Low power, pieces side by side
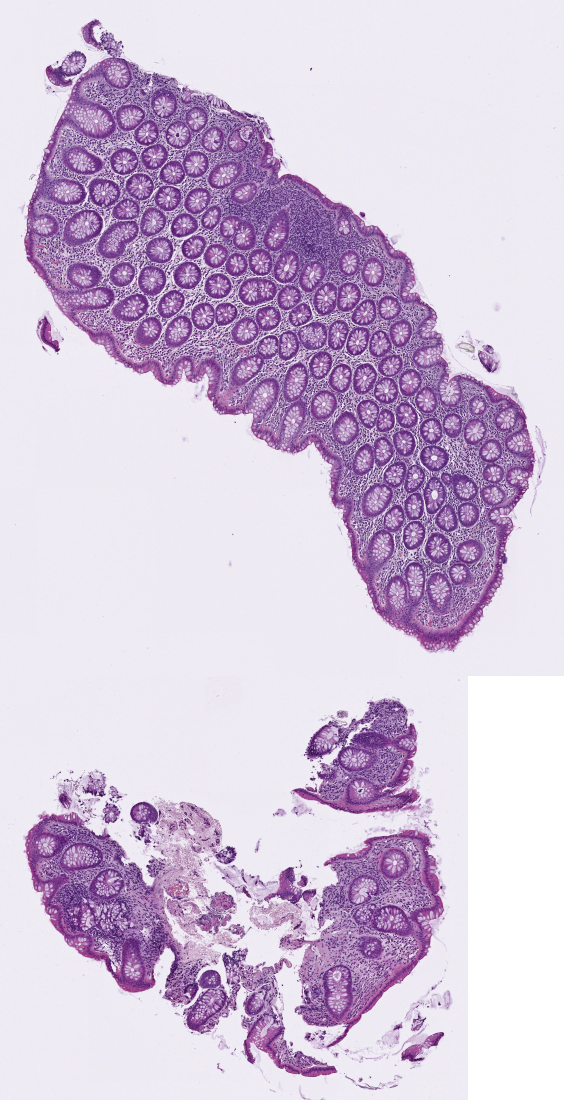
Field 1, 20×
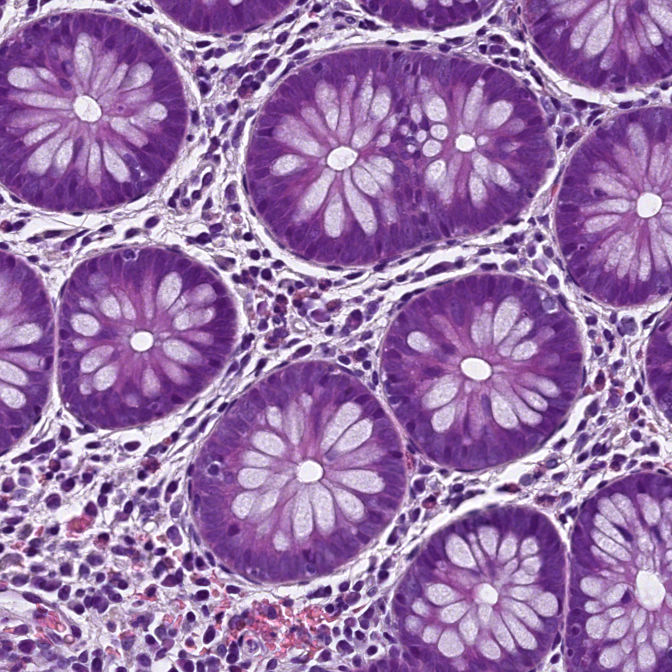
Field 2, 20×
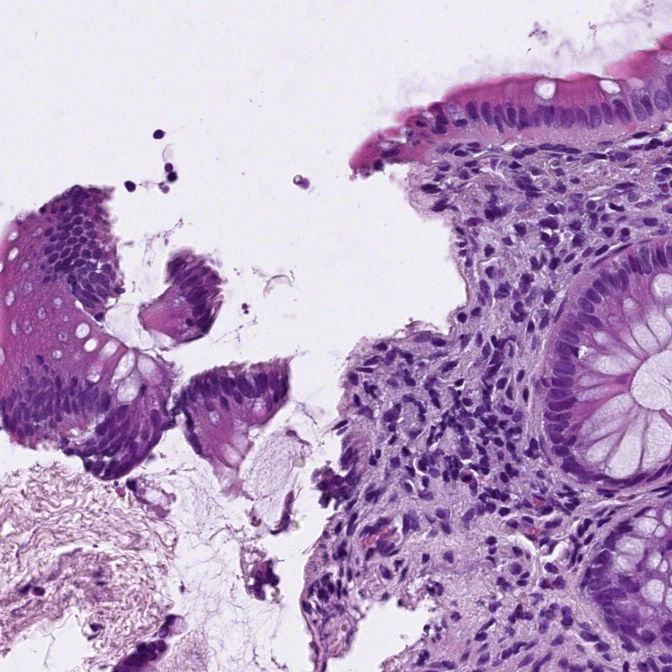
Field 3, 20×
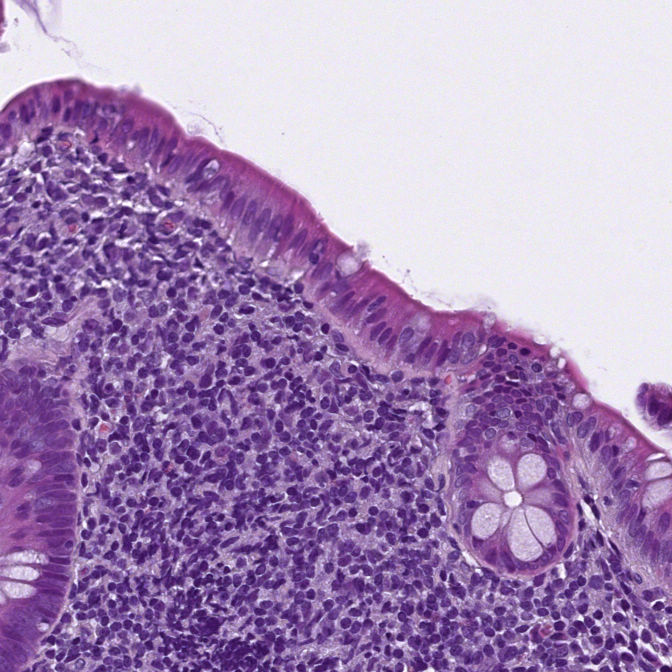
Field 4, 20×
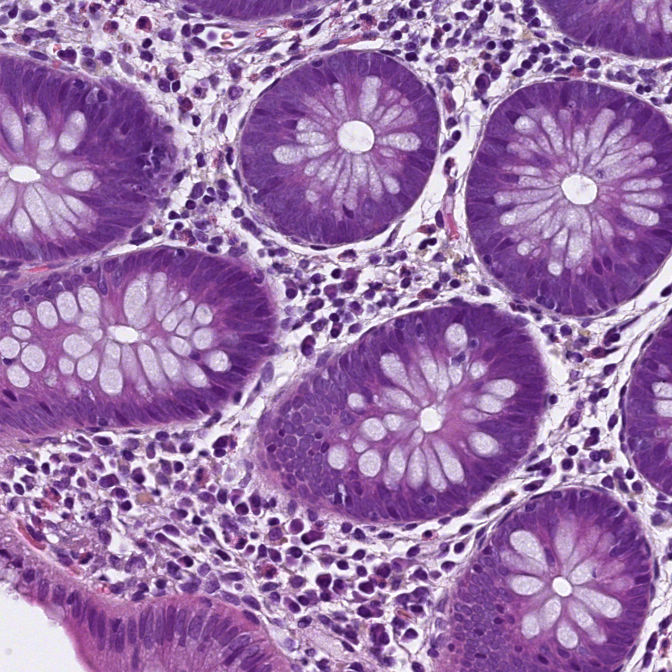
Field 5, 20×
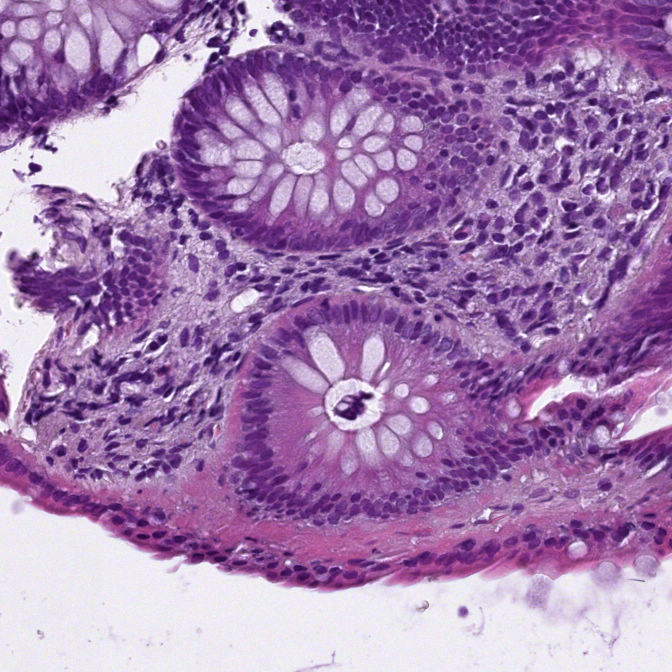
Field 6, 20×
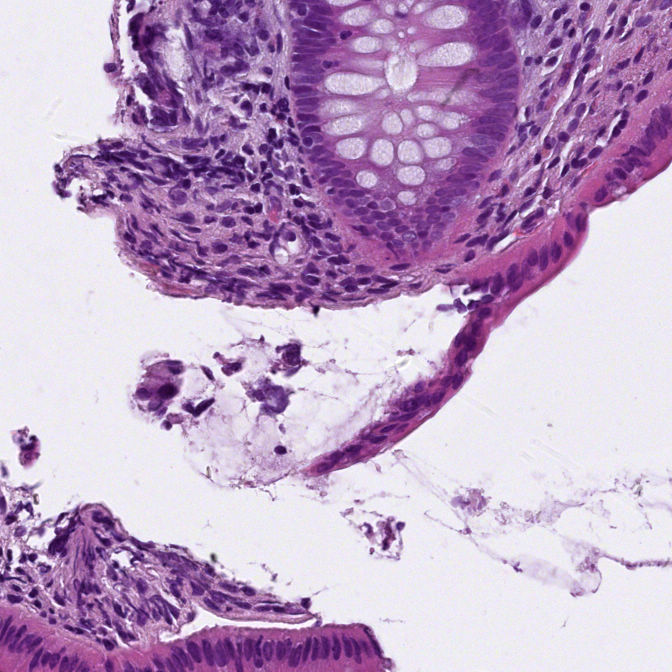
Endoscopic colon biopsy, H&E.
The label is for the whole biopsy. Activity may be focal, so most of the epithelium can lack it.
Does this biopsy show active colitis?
Colonic mucosa without active inflammation.